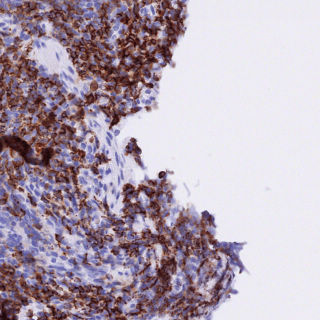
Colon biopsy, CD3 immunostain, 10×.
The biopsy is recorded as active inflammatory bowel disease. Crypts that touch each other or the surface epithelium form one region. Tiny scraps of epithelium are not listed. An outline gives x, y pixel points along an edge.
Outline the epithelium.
There is no epithelium in this field.